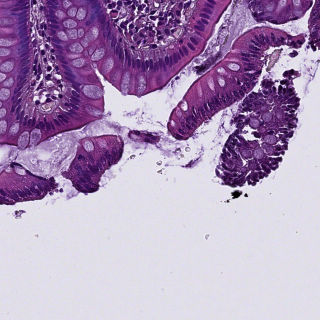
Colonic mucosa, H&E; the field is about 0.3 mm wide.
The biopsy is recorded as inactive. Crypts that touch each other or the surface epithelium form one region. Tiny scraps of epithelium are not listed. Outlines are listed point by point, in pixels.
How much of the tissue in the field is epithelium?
About 70%.
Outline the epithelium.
(0, 148) (24, 151) (87, 131) (104, 117) (105, 82) (136, 97) (162, 89) (204, 50) (232, 0) (195, 0) (178, 33) (143, 50) (123, 42) (102, 0) (42, 0) (63, 83) (45, 106) (31, 91) (31, 0) (0, 0)
(319, 0) (243, 0) (258, 24) (210, 60) (172, 111) (168, 133) (183, 141) (215, 115) (236, 108) (216, 169) (224, 185) (254, 186) (282, 162) (299, 122) (298, 72) (288, 70) (278, 84) (260, 77) (272, 49) (304, 43) (304, 36) (281, 27) (306, 14) (309, 46) (319, 49)
(0, 206) (38, 200) (53, 190) (56, 182) (51, 176) (35, 174) (16, 165) (0, 175)
(160, 135) (156, 131) (131, 129) (125, 137) (119, 134) (88, 134) (78, 142) (75, 156) (64, 176) (81, 193) (94, 192) (104, 174) (122, 158) (128, 140) (155, 146)